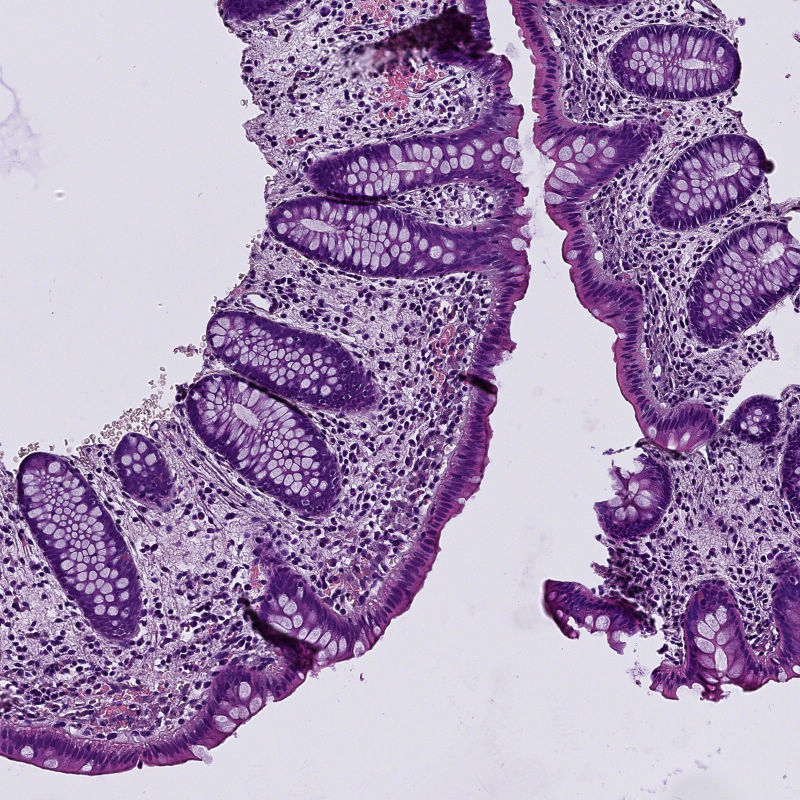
Colonic mucosa, H&E; the field is about 0.7 mm wide.
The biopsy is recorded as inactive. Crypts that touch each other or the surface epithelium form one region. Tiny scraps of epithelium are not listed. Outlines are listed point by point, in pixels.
Epithelium:
488,0 461,0 461,11 391,33 373,45 377,51 425,50 437,61 471,72 486,91 476,124 443,135 361,146 319,160 308,176 323,195 286,201 269,218 277,240 346,272 414,280 483,271 491,280 489,317 467,375 470,396 464,426 412,546 368,603 347,616 324,605 303,577 287,568 278,570 254,622 272,653 268,667 224,669 202,709 179,729 145,742 109,742 0,721 1,756 89,777 196,760 269,702 289,697 309,675 364,655 410,608 436,561 443,530 482,483 494,433 490,416 498,401 495,368 514,346 512,318 531,276 528,190 515,167 518,157 508,146 518,138 525,112 511,91 510,61 492,51; excluding 494,201 491,213 483,222 457,228 423,223 383,206 400,194 446,183 475,183
224,10 233,19 253,22 286,9 300,0 226,0
509,0 534,66 533,141 553,163 544,183 545,209 565,232 562,258 569,266 577,296 592,315 614,331 612,351 618,384 648,440 671,453 688,453 717,438 719,428 705,405 690,399 679,407 663,407 654,398 643,354 643,297 638,289 612,279 602,269 585,218 585,203 622,168 641,160 659,137 660,128 652,121 626,121 602,127 569,120 561,105 564,68 545,21 545,8 550,1 610,7 636,0
609,55 621,86 658,101 714,97 735,86 742,71 738,52 723,36 687,25 643,26 624,36
761,146 745,135 721,134 689,147 656,188 651,206 655,222 688,233 746,202 769,167
786,225 750,224 709,255 687,298 691,330 700,342 715,347 736,339 799,288 799,245
220,311 209,321 205,340 233,372 210,375 191,387 186,400 191,426 206,446 259,490 306,517 328,514 342,489 338,463 320,431 292,402 361,416 375,409 377,386 342,346 323,335 252,312
33,453 16,477 22,515 59,584 93,628 126,643 139,631 142,609 133,557 82,474 58,455
130,433 113,456 118,478 132,497 157,505 169,497 174,486 167,461 152,440
650,456 640,460 638,471 619,475 614,496 596,506 599,523 611,537 628,541 648,533 661,521 671,502 670,472
757,395 746,400 734,412 730,428 739,440 751,445 764,445 773,441 782,420 776,402 769,396
799,424 789,437 780,469 782,487 799,518
545,584 545,609 567,637 574,638 584,628 604,634 610,647 620,651 624,647 621,637 637,632 642,617 630,604 601,599 573,581 549,580
796,562 780,558 775,564 777,583 772,612 780,635 775,650 757,654 750,647 731,594 722,581 714,579 702,586 687,606 683,619 686,663 657,667 650,676 651,689 673,700 683,687 700,688 702,697 720,693 723,685 751,691 770,681 783,683 799,678
Epithelium makes up about 45% of the tissue, in 14 regions, 6 cut by the border.